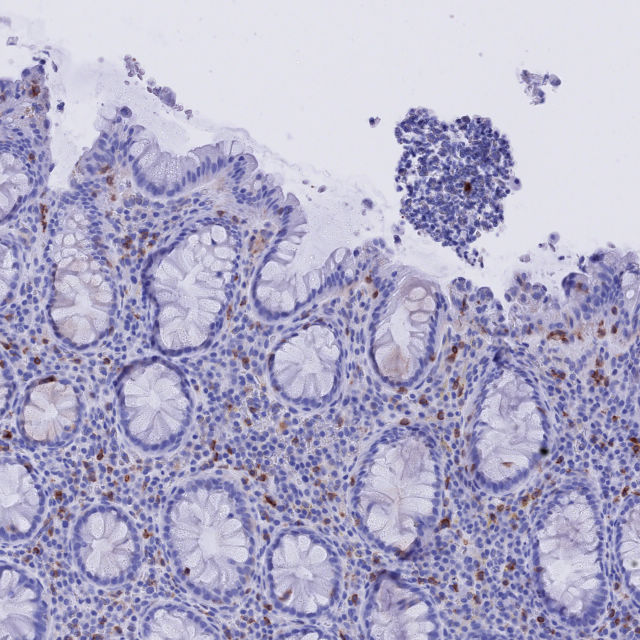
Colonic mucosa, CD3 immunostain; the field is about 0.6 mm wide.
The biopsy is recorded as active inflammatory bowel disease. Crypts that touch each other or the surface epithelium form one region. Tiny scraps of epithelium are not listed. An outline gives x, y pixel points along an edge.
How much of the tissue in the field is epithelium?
About 45%.
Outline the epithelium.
(35, 119) (20, 119) (0, 132) (0, 225) (39, 195) (49, 178) (49, 140)
(47, 68) (39, 63) (29, 64) (20, 70) (17, 78) (0, 76) (0, 103) (9, 101) (32, 101) (39, 105) (49, 103) (54, 91)
(102, 119) (98, 136) (76, 164) (45, 226) (46, 312) (60, 342) (76, 351) (93, 349) (117, 326) (120, 292) (105, 214) (121, 181) (130, 178) (161, 198) (209, 184) (222, 196) (220, 208) (187, 225) (143, 261) (143, 298) (152, 305) (150, 342) (157, 351) (174, 358) (214, 342) (239, 283) (245, 228) (269, 220) (276, 236) (249, 290) (257, 314) (280, 321) (364, 284) (374, 297) (368, 356) (377, 376) (393, 389) (406, 390) (426, 373) (436, 357) (447, 299) (436, 282) (395, 263) (384, 239) (342, 247) (321, 265) (299, 272) (295, 261) (306, 236) (306, 213) (249, 149) (222, 140) (178, 155) (164, 149) (125, 106)
(3, 237) (0, 237) (0, 309) (15, 299) (23, 276) (23, 260) (19, 247)
(635, 255) (600, 251) (580, 269) (559, 280) (562, 319) (571, 341) (579, 343) (595, 332) (613, 332) (620, 338) (639, 333) (639, 263)
(0, 351) (0, 421) (8, 413) (16, 389) (13, 370)
(40, 376) (28, 386) (18, 406) (17, 429) (33, 447) (62, 448) (82, 428) (85, 402) (72, 381) (54, 375)
(135, 359) (122, 368) (115, 382) (119, 422) (133, 445) (162, 453) (188, 433) (196, 402) (189, 379) (174, 361)
(324, 318) (295, 327) (267, 359) (272, 388) (298, 407) (327, 407) (344, 381) (346, 339) (336, 323)
(505, 358) (496, 359) (482, 379) (467, 417) (470, 472) (494, 494) (523, 484) (542, 464) (552, 436) (538, 386)
(0, 459) (0, 541) (18, 542) (29, 538) (42, 522) (46, 495) (33, 466) (21, 458)
(87, 510) (74, 525) (71, 551) (81, 573) (99, 586) (134, 580) (143, 563) (142, 541) (135, 523) (123, 510) (110, 505)
(194, 479) (167, 504) (162, 536) (180, 582) (200, 599) (225, 605) (243, 595) (254, 572) (254, 520) (234, 482) (223, 476)
(403, 424) (382, 434) (365, 452) (351, 482) (350, 505) (356, 527) (372, 545) (409, 559) (421, 551) (438, 519) (443, 475) (435, 439) (423, 427)
(575, 469) (538, 516) (530, 540) (531, 579) (551, 614) (585, 629) (605, 611) (608, 564) (597, 489) (586, 471)
(623, 506) (617, 519) (614, 552) (626, 588) (639, 603) (639, 495)
(0, 563) (0, 639) (45, 639) (49, 606) (41, 584) (23, 569)
(143, 613) (143, 639) (221, 639) (204, 618) (183, 605) (159, 604)
(288, 528) (277, 536) (266, 554) (268, 595) (276, 609) (288, 616) (319, 619) (339, 600) (342, 561) (332, 545) (314, 531)
(275, 639) (336, 639) (327, 632) (313, 626) (294, 628) (281, 632)
(377, 573) (362, 612) (366, 637) (440, 639) (439, 615) (425, 593) (397, 571)